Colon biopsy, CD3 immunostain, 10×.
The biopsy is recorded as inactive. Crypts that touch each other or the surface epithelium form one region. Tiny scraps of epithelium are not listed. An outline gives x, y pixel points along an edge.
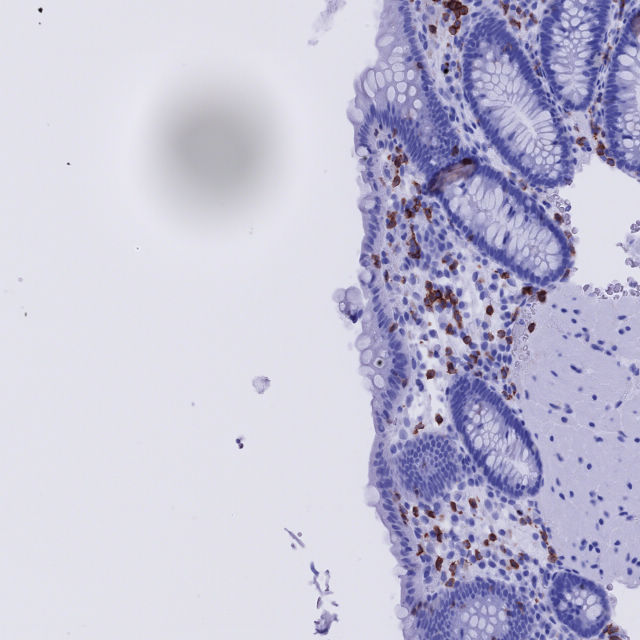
Epithelium:
(383, 0) (375, 39) (378, 59) (356, 81) (347, 112) (363, 237) (357, 281) (338, 295) (339, 311) (360, 324) (355, 345) (371, 395) (368, 502) (396, 561) (404, 639) (528, 639) (534, 618) (511, 586) (477, 577) (432, 595) (421, 583) (417, 545) (402, 501) (430, 501) (461, 482) (462, 455) (455, 439) (440, 431) (401, 445) (392, 442) (396, 409) (411, 368) (380, 270) (385, 192) (377, 138) (383, 133) (397, 137) (424, 190) (439, 201) (449, 220) (479, 251) (521, 279) (546, 286) (564, 277) (573, 250) (542, 208) (499, 171) (470, 155) (419, 44) (413, 1)
(491, 13) (476, 24) (464, 47) (462, 84) (470, 111) (498, 154) (530, 184) (566, 186) (576, 168) (564, 122) (516, 37)
(613, 0) (552, 0) (539, 29) (546, 79) (572, 111) (584, 110) (594, 97)
(639, 8) (628, 17) (627, 24) (612, 54) (604, 93) (605, 130) (609, 151) (619, 168) (639, 176)
(457, 376) (448, 390) (449, 412) (479, 469) (492, 486) (510, 497) (536, 495) (543, 486) (545, 469) (531, 434) (485, 381)
(564, 573) (555, 579) (550, 589) (552, 609) (563, 625) (582, 637) (594, 637) (611, 620) (607, 594) (585, 577)
Epithelium makes up about 45% of the tissue, in 6 regions, 3 cut by the border.